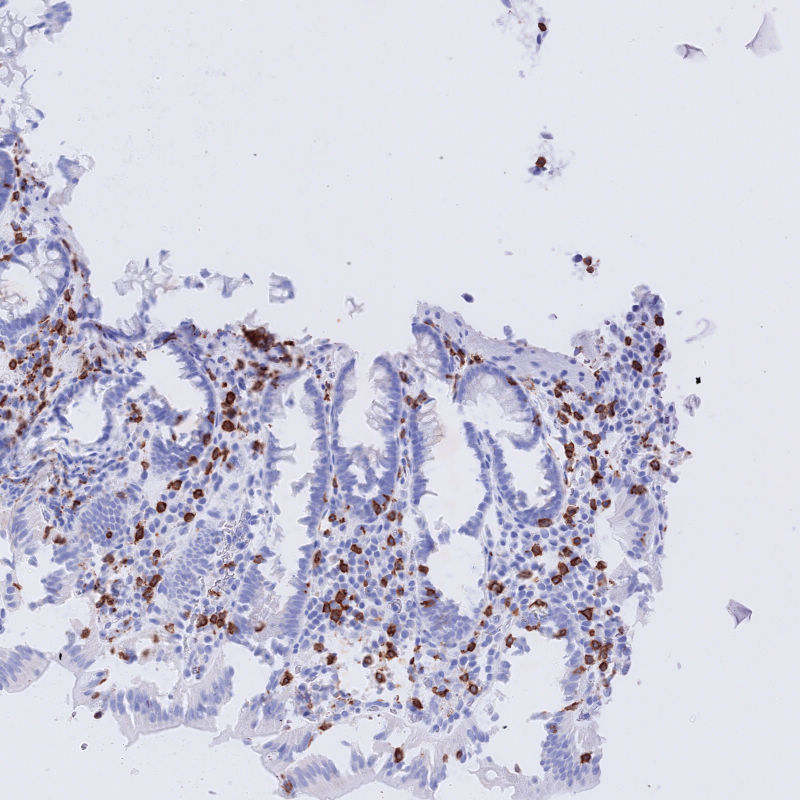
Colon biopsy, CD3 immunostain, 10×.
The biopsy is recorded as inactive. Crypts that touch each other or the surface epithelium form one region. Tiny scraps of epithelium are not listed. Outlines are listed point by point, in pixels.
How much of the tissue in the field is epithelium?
About 45%.
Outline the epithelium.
23,86 19,89 20,93 15,99 15,103 20,108 17,111 12,107 6,113 9,125 0,128 0,221 12,198 18,176 18,167 11,155 11,150 21,142 21,134 24,130 16,124 17,111 26,116 30,127 35,130 39,126 39,121 45,117 40,109 29,103 29,95
69,3 60,1 50,4 50,0 41,0 46,8 38,17 40,20 28,26 17,15 13,17 8,9 4,15 0,15 0,46 5,49 4,52 0,51 0,82 9,86 16,71 22,74 26,73 26,69 16,62 27,44 24,39 26,33 39,32 42,29 43,34 52,41 53,34 60,32 72,18 72,9
57,239 32,237 0,258 0,308 7,311 6,319 0,316 0,347 47,319 65,293 71,257; excluding 11,264 20,265 26,268 29,272 34,268 40,270 36,275 36,278 42,286 38,292 39,298 29,311 22,314 19,312 19,308 28,303 27,298 17,292 10,293 7,288 6,279 2,277 2,273 5,270 8,270
204,284 196,276 193,277 189,275 179,276 182,279 181,285 177,284 175,280 170,282 172,270 163,264 170,255 169,251 163,248 158,253 158,264 161,267 161,270 166,274 161,282 156,282 154,280 154,276 157,272 152,269 148,257 146,257 141,270 138,269 136,262 133,260 129,261 124,271 127,278 121,278 115,283 115,290 120,296 123,296 129,290 132,290 134,283 139,284 141,287 142,297 141,300 136,303 138,311 135,312 129,320 118,321 115,327 96,323 91,318 97,318 100,315 101,305 97,299 86,296 82,299 77,312 78,316 83,320 79,327 83,332 94,336 106,335 111,339 128,343 141,341 149,334 149,325 151,321 147,313 150,308 157,303 156,290 158,288 161,288 162,293 166,294 169,291 173,292 179,290 181,287 202,290
143,374 137,372 121,376 91,373 79,376 47,406 41,419 16,451 13,465 19,468 38,457 57,451 72,455 105,445 115,429 115,416 119,414 128,393 140,386 145,378; excluding 104,392 101,409 104,412 103,419 105,423 101,429 101,435 93,442 83,443 76,439 69,439 66,436 51,435 45,439 42,438 45,429 50,423 56,422 60,430 66,433 73,428 72,424 65,416 68,413 67,406 69,404 75,406 88,389 94,400 97,399 102,391
190,322 181,324 172,332 159,334 153,345 156,349 167,347 168,353 175,356 176,361 182,365 179,368 181,378 187,379 192,386 203,393 206,407 196,415 197,418 194,423 196,426 188,432 177,433 174,428 188,419 191,410 179,411 172,407 168,400 153,387 141,396 155,426 147,466 152,475 159,479 168,479 177,472 192,466 209,445 215,429 217,397 214,388 190,349 190,344 199,337 199,330
199,271 199,275 209,284 213,280 219,280 222,283 222,285 217,288 223,298 231,297 233,292 242,283 253,284 253,281 246,272 244,272 240,278 236,279 217,271 212,274 205,267 201,268
423,323 414,323 411,327 416,347 414,352 381,354 373,360 368,376 373,380 372,387 384,394 378,397 379,402 372,402 366,415 368,424 384,438 382,450 362,443 351,447 341,444 339,415 357,390 354,385 354,354 339,369 330,406 327,405 326,397 316,378 308,376 304,380 304,393 299,405 310,419 310,427 318,432 310,448 315,450 318,456 313,461 313,471 307,472 298,481 293,481 290,486 292,495 295,496 310,484 309,499 305,507 307,515 301,517 298,522 307,527 306,535 311,542 298,548 303,556 297,559 298,569 291,574 287,582 295,592 287,597 280,609 281,596 276,594 275,588 286,568 281,564 280,556 267,545 267,536 262,537 259,549 241,579 233,612 224,630 227,642 247,648 255,657 260,657 258,662 261,664 266,663 273,667 274,656 282,657 282,666 272,670 265,691 242,705 235,730 232,731 229,726 225,734 228,740 230,737 240,739 244,745 260,754 262,765 278,780 280,795 285,799 295,798 299,794 319,799 335,799 373,781 396,789 411,787 414,796 433,799 438,784 447,777 449,757 452,756 463,764 474,753 480,752 485,741 485,734 473,716 462,721 451,735 442,739 431,737 432,732 410,726 411,733 399,746 392,746 387,738 396,727 400,732 407,725 389,712 377,712 376,716 383,717 385,723 383,729 372,738 373,754 365,758 357,744 345,740 342,743 350,748 349,765 352,775 347,772 343,776 331,759 320,754 311,754 299,760 296,766 288,767 295,761 294,752 302,753 318,735 334,725 348,723 352,726 358,718 373,719 373,716 368,714 314,724 308,722 305,726 292,729 292,721 286,718 289,709 285,705 289,700 293,706 292,714 300,715 295,701 295,678 290,672 290,652 296,646 303,630 305,611 311,596 311,569 319,548 321,521 329,504 332,477 335,475 339,482 345,508 351,517 366,524 372,524 379,519 397,490 401,475 398,420 403,384 397,367 404,366 417,375 423,385 426,384 427,373 450,385 453,403 458,404 460,412 465,405 477,403 479,394 492,396 504,414 509,414 512,420 525,424 522,433 510,432 506,435 516,449 530,451 545,436 542,414 531,396 511,373 495,364 479,362 455,377 444,341 431,326
299,367 295,367 289,371 281,371 271,379 265,389 258,410 259,420 265,427 263,486 267,497 271,496 271,490 278,484 281,477 281,472 276,468 276,464 280,461 295,463 292,454 286,453 295,450 296,446 281,447 279,445 279,439 270,429 273,426 272,422 275,418 281,418 285,415 285,407 293,408 295,405 293,392 291,391 289,393 288,389 299,378 307,374
272,272 269,276 271,280 269,283 269,301 271,303 285,303 288,300 294,299 295,288 292,281 286,276 277,275
145,477 105,492 80,514 78,530 72,537 62,534 50,536 36,506 39,492 33,486 27,488 21,500 12,508 0,512 0,536 8,539 12,552 10,559 4,558 1,561 11,570 5,574 5,579 0,581 0,599 5,604 0,608 0,635 5,631 6,612 16,610 23,602 20,594 23,587 15,574 16,565 22,560 22,556 28,555 28,564 36,567 38,563 35,553 39,549 39,540 44,545 51,545 51,562 65,565 64,568 49,572 41,579 46,595 28,606 33,611 45,604 64,603 78,584 93,555 92,545 97,545 100,550 109,550 125,541 129,514 143,499
422,388 412,404 409,418 410,503 419,538 413,546 412,553 418,564 417,570 420,578 420,612 429,635 442,646 452,647 473,631 487,605 487,599 483,598 477,606 470,608 471,616 466,613 460,614 460,604 452,598 442,599 442,593 428,577 427,561 429,556 438,550 437,545 448,544 451,534 456,531 475,539 482,536 485,514 494,501 493,479 516,518 525,525 534,528 542,528 555,521 562,511 567,490 555,450 548,447 542,451 543,456 537,465 544,478 551,484 546,489 539,489 536,494 537,497 544,497 544,503 540,506 537,503 531,505 527,494 515,489 512,483 514,477 506,470 507,465 504,461 503,451 489,430 481,432 474,423 467,420 462,424 466,445 474,451 474,456 479,462 480,471 477,480 482,483 486,493 475,513 456,531 444,525 439,519 434,526 439,531 435,540 430,533 425,516 418,506 421,498 430,492 427,488 429,479 425,476 423,466 427,461 434,459 431,447 445,437 445,428 438,419 434,399
615,472 605,481 608,487 607,492 616,495 614,513 608,520 609,526 614,530 624,529 618,535 627,542 627,545 625,546 620,540 618,542 627,557 634,561 647,562 655,532 657,509 643,485 629,475
207,521 198,524 174,559 150,609 131,628 132,637 117,644 99,642 91,608 88,626 71,619 72,628 64,632 67,643 58,659 75,677 73,706 97,707 96,720 109,709 129,746 140,734 181,725 213,732 220,706 233,696 234,668 224,666 223,657 196,683 181,681 188,616 227,539 224,528; excluding 86,670 95,662 97,657 105,657 105,650 107,649 111,655 116,655 125,664 137,662 142,665 151,660 167,664 172,661 178,670 179,678 172,691 165,694 158,692 155,683 141,680 139,677 132,682 135,686 125,691 117,690 114,683 107,690 98,691 94,689 107,681 109,670 106,668 94,672 87,672
555,598 537,599 519,609 508,625 501,652 515,647 511,655 522,655 529,649 524,637 517,637 510,631 512,626 537,632 548,639 566,641 564,658 567,660 559,682 565,705 553,713 546,710 532,713 527,719 546,721 543,726 547,734 541,743 539,760 544,778 523,775 517,763 510,772 505,766 495,764 489,755 483,760 477,759 479,768 474,772 489,789 496,785 502,790 513,786 512,799 547,799 554,793 575,794 600,782 603,753 599,746 603,740 594,725 581,726 573,715 586,674 582,651 576,645 578,632 570,613
625,558 616,570 618,583 615,587 615,597 622,602 636,594 638,612 647,615 651,611 647,603 653,600 652,590 655,589 658,592 662,589 660,569 648,564 634,569
49,654 27,644 18,644 12,649 0,646 0,690 24,690 49,667 52,660